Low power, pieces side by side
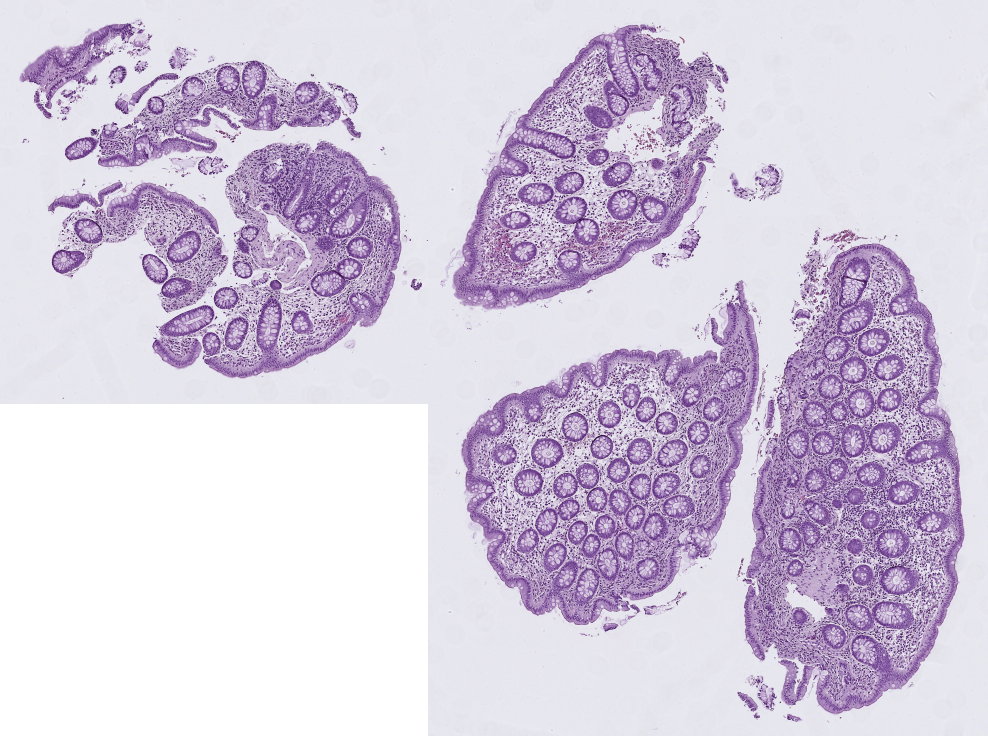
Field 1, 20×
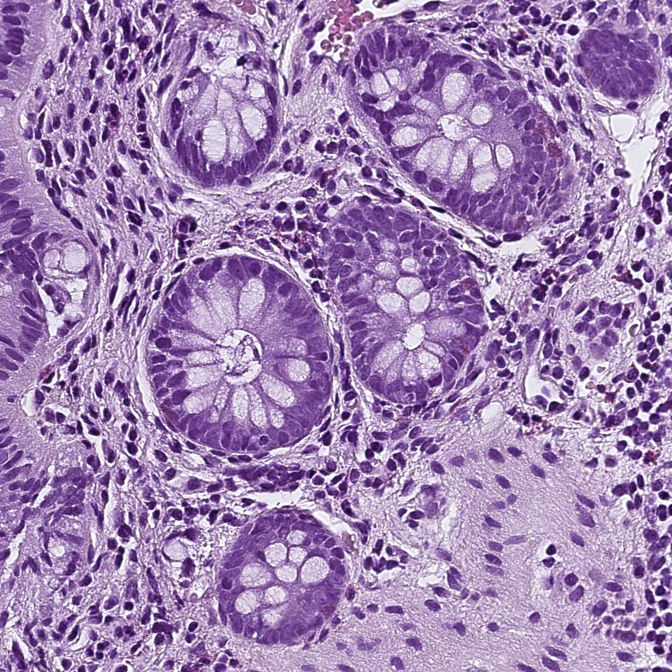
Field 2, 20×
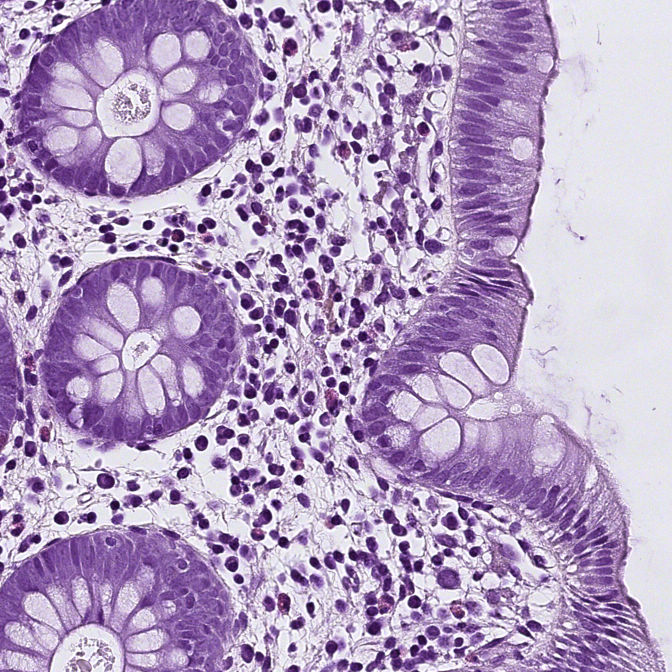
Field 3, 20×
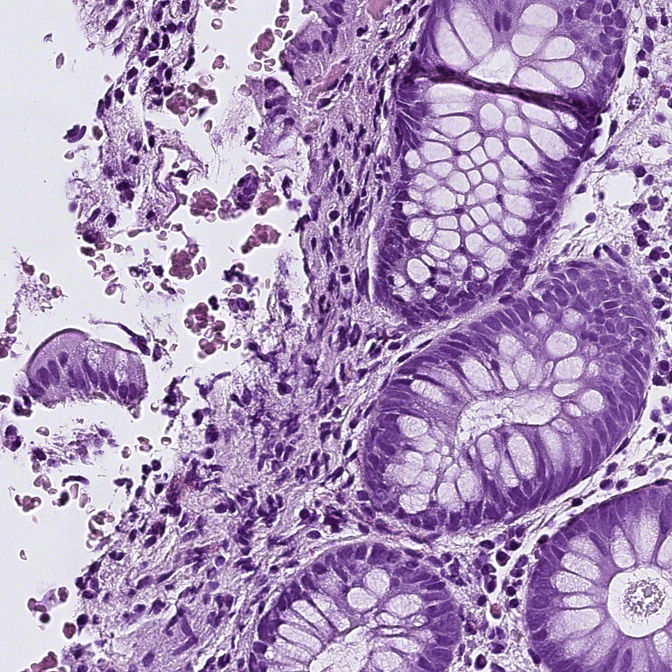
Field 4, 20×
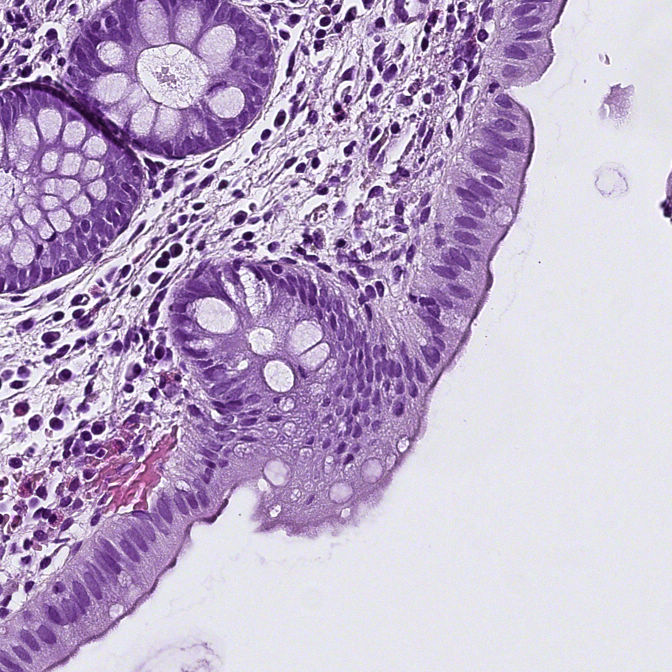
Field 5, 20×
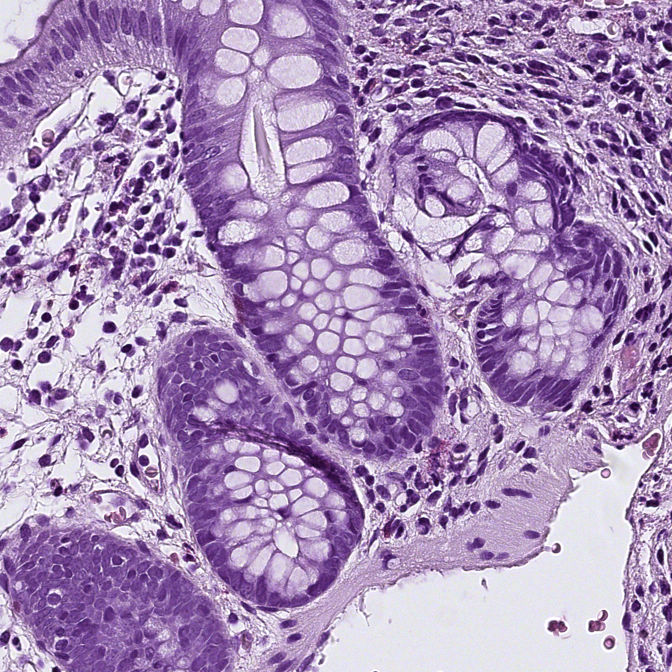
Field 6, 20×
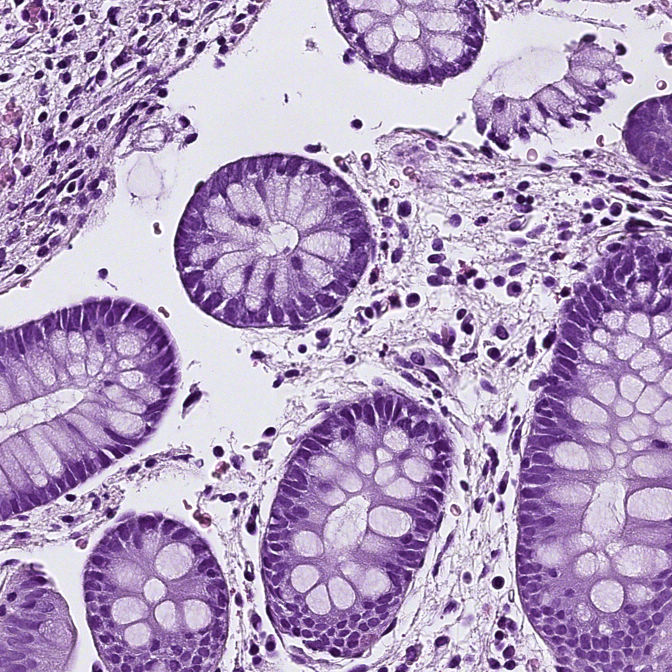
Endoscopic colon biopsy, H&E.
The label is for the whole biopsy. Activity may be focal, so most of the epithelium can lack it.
No active colitis: no neutrophils within the epithelium.